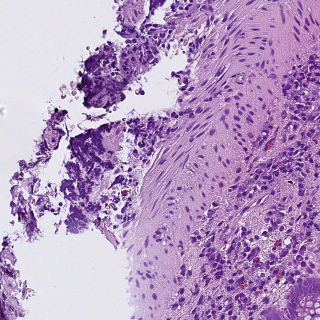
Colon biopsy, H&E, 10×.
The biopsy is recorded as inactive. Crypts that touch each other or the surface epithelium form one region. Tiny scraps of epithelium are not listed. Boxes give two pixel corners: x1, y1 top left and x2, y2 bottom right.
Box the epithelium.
x1=260 y1=277 x2=319 y2=319
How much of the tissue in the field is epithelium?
Under 5%.